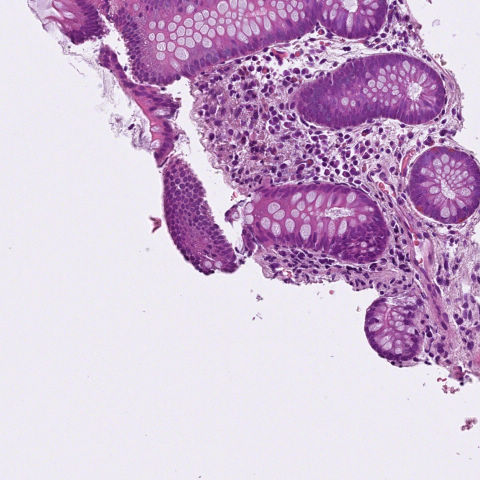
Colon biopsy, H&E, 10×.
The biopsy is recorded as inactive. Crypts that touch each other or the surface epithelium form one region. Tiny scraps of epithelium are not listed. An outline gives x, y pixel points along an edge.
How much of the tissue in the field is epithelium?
About 50%.
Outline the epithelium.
(49, 18) (77, 45) (101, 36) (104, 17) (124, 40) (127, 66) (109, 47) (97, 49) (97, 60) (147, 120) (138, 145) (162, 169) (169, 235) (185, 259) (208, 276) (232, 274) (237, 258) (214, 219) (202, 182) (185, 161) (169, 157) (178, 137) (179, 105) (158, 88) (318, 27) (351, 40) (374, 36) (389, 6) (387, 0) (52, 0) (55, 13)
(447, 93) (433, 67) (411, 55) (384, 53) (350, 60) (306, 84) (293, 100) (303, 118) (338, 130) (376, 119) (427, 124) (442, 113)
(224, 215) (230, 224) (241, 221) (241, 241) (249, 249) (302, 248) (361, 265) (379, 258) (390, 240) (377, 203) (360, 188) (337, 183) (261, 185)
(440, 146) (416, 161) (408, 193) (420, 212) (442, 224) (454, 225) (466, 220) (479, 206) (479, 166) (470, 154)
(391, 289) (371, 303) (365, 316) (364, 331) (370, 345) (380, 356) (400, 365) (414, 359) (421, 351) (420, 314) (425, 303) (411, 290)